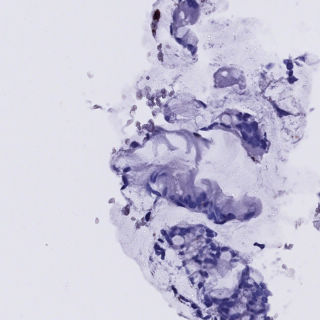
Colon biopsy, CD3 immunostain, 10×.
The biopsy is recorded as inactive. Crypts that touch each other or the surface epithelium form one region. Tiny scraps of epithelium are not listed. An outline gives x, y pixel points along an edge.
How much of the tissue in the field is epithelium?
About 40%.
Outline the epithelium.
112,151 109,167 120,178 119,189 126,203 130,200 133,207 133,200 124,193 133,188 138,196 152,198 147,212 165,200 178,207 199,211 216,225 234,220 248,221 261,211 261,203 253,197 244,196 235,201 225,196 220,187 209,179 201,180 204,188 195,183 196,166 201,159 200,145 208,147 212,142 197,130 167,130 150,120 142,126 136,125 137,134 143,136 141,140 126,138 122,146; excluding 137,151 143,148 149,140 151,140 155,144 164,143 169,151 174,151 178,148 170,143 166,135 175,134 182,137 185,140 187,149 186,153 190,151 190,147 192,145 195,147 196,154 194,162 196,166 193,168 189,168 182,164 181,160 177,158 168,161 164,156 158,159 155,147 154,148 155,158 151,161 143,159 137,153
154,101 154,104 158,106 154,110 155,113 162,112 164,119 169,123 194,124 197,116 204,117 200,109 207,110 210,105 209,101 205,103 189,93 176,93 173,90 166,91 164,97 160,94
182,0 173,12 171,31 179,45 196,54 199,50 199,41 191,31 191,27 199,18 199,8 194,0
199,128 203,131 218,128 234,134 246,154 254,162 268,149 270,144 262,129 261,119 256,120 249,113 234,109 225,109 217,116 217,121 213,120 208,125
160,229 148,261 153,263 156,257 164,260 167,249 176,252 180,258 177,268 184,271 199,301 179,293 172,284 169,289 197,319 275,319 270,314 272,292 255,277 257,272 247,254 219,242 218,232 201,222 181,222